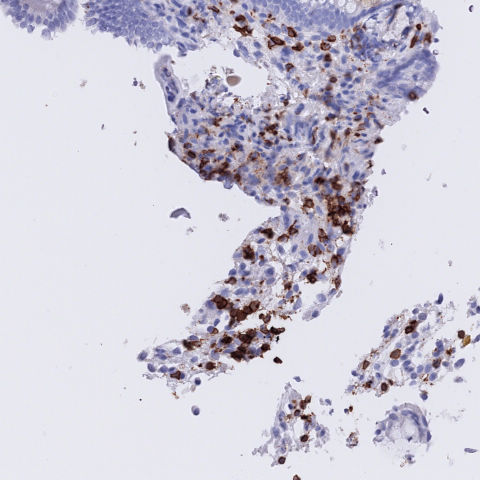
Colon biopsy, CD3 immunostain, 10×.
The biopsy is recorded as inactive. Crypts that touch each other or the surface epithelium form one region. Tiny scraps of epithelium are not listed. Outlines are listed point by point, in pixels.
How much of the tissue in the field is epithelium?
About 20%.
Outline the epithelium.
0,0 3,11 17,27 32,33 42,26 41,36 46,40 73,24 80,7 85,27 142,45 161,37 162,24 146,7 147,0
233,0 308,32 350,34 357,52 368,63 374,88 391,101 415,103 428,92 439,71 429,48 406,52 407,45 418,41 427,28 429,13 415,4 417,0
375,424 373,433 379,442 395,438 409,443 428,445 432,442 431,430 426,422 424,411 415,403 394,406